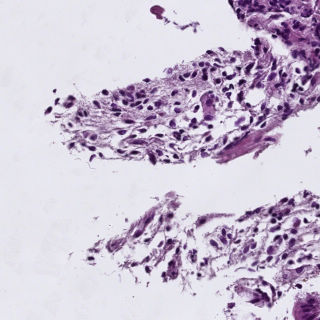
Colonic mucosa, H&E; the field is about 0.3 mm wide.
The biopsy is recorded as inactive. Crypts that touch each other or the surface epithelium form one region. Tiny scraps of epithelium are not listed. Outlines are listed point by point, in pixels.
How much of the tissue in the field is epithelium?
Under 5%.
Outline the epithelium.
(318, 294) (315, 292) (308, 292) (300, 296) (296, 300) (294, 307) (295, 319) (319, 319)